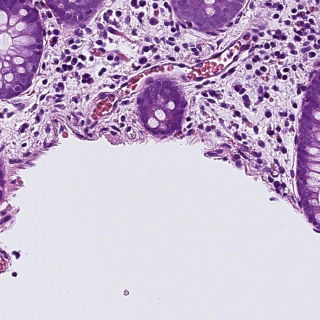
Colonic mucosa, H&E; the field is about 0.3 mm wide.
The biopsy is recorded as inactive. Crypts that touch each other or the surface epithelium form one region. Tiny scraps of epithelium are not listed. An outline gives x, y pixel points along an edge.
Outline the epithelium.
28,0 0,0 0,100 29,88 41,63 46,30
44,0 61,24 73,28 87,24 105,0
159,76 149,79 138,95 137,115 148,133 165,138 181,129 188,103 175,80
170,0 179,18 205,33 228,24 246,0
319,71 304,95 296,139 299,204 319,232
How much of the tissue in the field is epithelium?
About 25%.